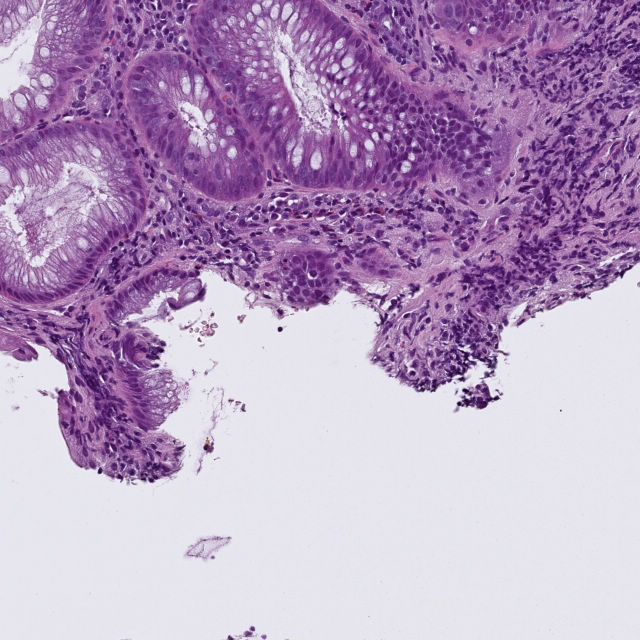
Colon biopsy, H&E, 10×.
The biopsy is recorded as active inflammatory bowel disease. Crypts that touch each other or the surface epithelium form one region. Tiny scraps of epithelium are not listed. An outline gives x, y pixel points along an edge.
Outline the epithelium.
124,127 63,122 0,148 0,207 18,190 52,188 68,165 86,167 101,181 96,190 87,187 94,202 40,265 31,262 42,249 31,246 26,253 9,235 0,210 2,296 33,307 69,298 89,281 109,250 138,228 148,210 149,194
112,0 0,0 0,46 41,17 29,84 0,99 0,143 59,110 91,72 107,39
127,78 151,149 223,202 257,194 266,159 310,190 398,198 448,180 487,198 514,153 476,132 460,92 412,83 319,0 208,0 190,23 198,63 152,53; excluding 280,35 287,35 290,38 292,51 299,58 304,70 318,87 326,101 331,118 336,121 326,131 311,129 303,123 281,71 281,63 276,56 277,42
434,18 448,41 482,50 516,35 527,18 541,19 583,0 438,0
270,260 265,275 267,286 289,304 310,308 327,303 335,294 335,271 327,253 292,245
356,253 356,268 361,277 384,283 398,277 399,264 385,252 373,246 362,246
0,328 0,352 3,355 10,356 20,362 31,362 38,358 39,353 31,344
177,263 150,269 102,306 107,326 98,342 114,355 131,420 143,433 164,423 179,396 174,382 159,367 164,341 131,317 142,314 161,293 166,295 164,304 175,311 204,298 206,289 197,272
64,393 56,400 62,435 73,461 78,466 87,469 94,466 96,461 79,423 73,400 68,394
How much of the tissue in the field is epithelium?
About 40%.